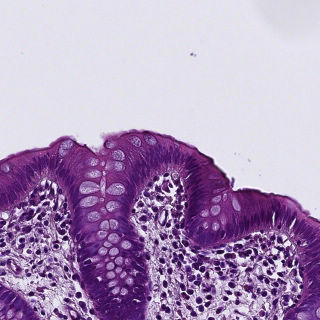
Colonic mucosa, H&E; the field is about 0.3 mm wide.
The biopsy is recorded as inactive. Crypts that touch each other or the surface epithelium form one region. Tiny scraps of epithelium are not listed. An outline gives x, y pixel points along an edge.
Epithelium:
0,161 0,213 42,183 54,183 66,194 81,284 99,319 146,318 153,286 149,256 132,212 141,191 163,174 183,183 188,204 184,226 202,247 251,233 285,236 295,247 303,284 298,303 283,319 319,319 319,221 286,197 235,189 212,159 192,146 153,131 131,130 106,136 99,147 65,136
0,282 0,319 41,319 27,300 18,292
Epithelium makes up about 50% of the tissue, in 2 regions, 2 cut by the border.